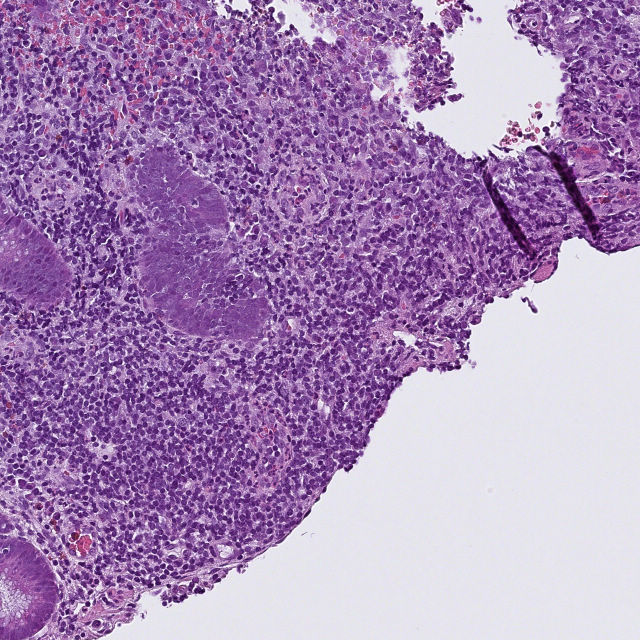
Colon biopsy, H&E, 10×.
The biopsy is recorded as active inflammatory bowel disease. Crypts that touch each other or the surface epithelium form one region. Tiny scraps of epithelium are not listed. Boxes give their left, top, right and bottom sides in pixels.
Epithelium:
left=0, top=195, right=71, bottom=305
left=127, top=146, right=269, bottom=340
left=0, top=512, right=59, bottom=639
Epithelium makes up about 10% of the tissue, in 3 regions, 2 cut by the border.